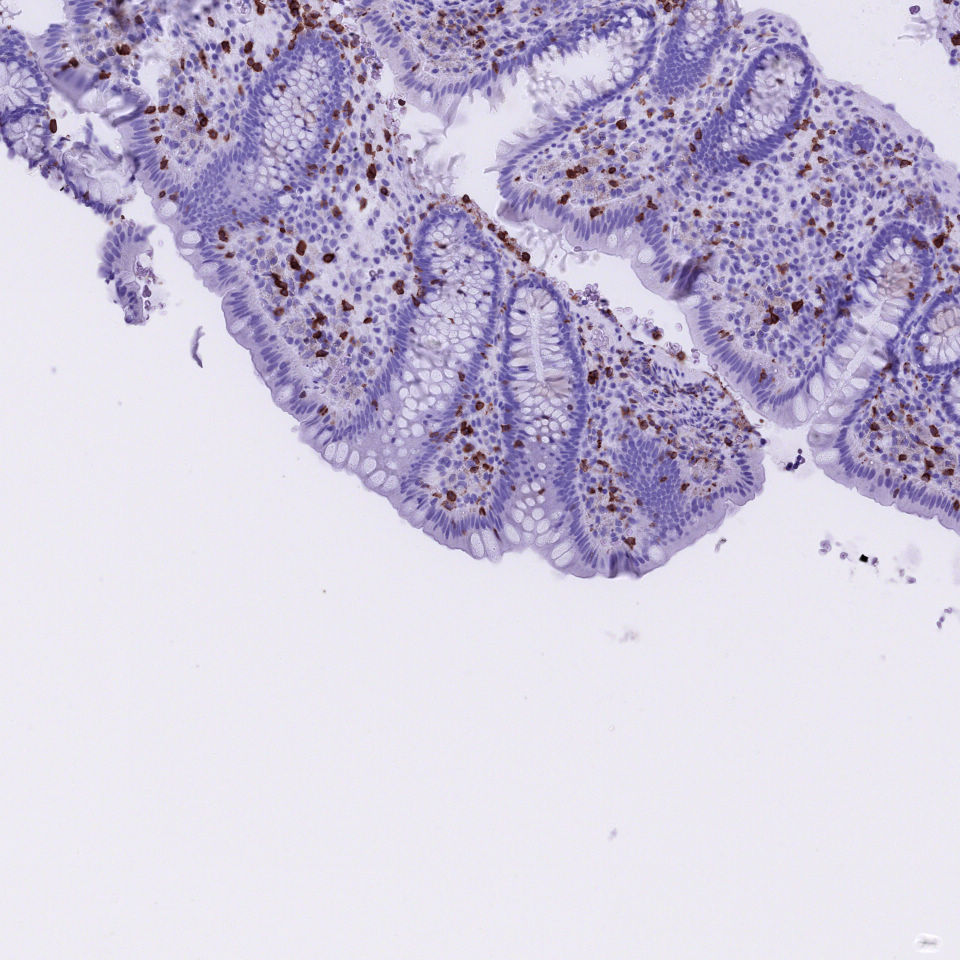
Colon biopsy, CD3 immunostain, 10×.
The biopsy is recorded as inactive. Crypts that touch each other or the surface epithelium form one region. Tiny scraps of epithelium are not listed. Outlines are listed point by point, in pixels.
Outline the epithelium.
(0, 46) (7, 154) (110, 226) (97, 272) (126, 323) (144, 320) (134, 264) (154, 230) (123, 213) (139, 187) (180, 258) (221, 299) (227, 333) (248, 352) (273, 403) (298, 422) (304, 444) (439, 545) (490, 562) (529, 549) (563, 575) (638, 580) (763, 492) (763, 448) (730, 449) (725, 476) (702, 489) (670, 446) (619, 418) (609, 429) (610, 454) (639, 532) (621, 544) (601, 542) (578, 486) (591, 403) (577, 330) (557, 285) (530, 273) (506, 299) (498, 369) (504, 457) (489, 499) (471, 509) (444, 504) (435, 469) (481, 383) (505, 284) (501, 255) (453, 203) (437, 204) (417, 229) (415, 290) (390, 315) (388, 354) (362, 397) (337, 408) (263, 310) (232, 245) (305, 201) (346, 124) (348, 65) (332, 35) (311, 29) (279, 49) (250, 90) (235, 137) (190, 169) (165, 151) (151, 96) (93, 71) (79, 53) (109, 0) (59, 0) (65, 20) (31, 39) (36, 57); excluding (52, 96) (57, 94) (68, 103) (72, 110) (78, 115) (90, 113) (97, 114) (106, 126) (112, 130) (115, 130) (119, 134) (119, 145) (121, 151) (116, 152) (108, 145) (102, 143) (94, 130) (90, 127) (86, 129) (84, 138) (82, 140) (75, 141) (68, 148) (62, 146) (56, 147) (54, 145) (54, 140) (58, 131) (58, 121) (52, 114) (52, 108) (50, 105) (50, 99)
(349, 0) (352, 20) (387, 64) (401, 97) (434, 115) (445, 129) (460, 118) (458, 107) (466, 96) (473, 103) (478, 92) (495, 107) (506, 99) (506, 82) (514, 87) (522, 70) (528, 76) (535, 125) (519, 130) (514, 141) (504, 140) (488, 169) (498, 175) (496, 189) (502, 199) (496, 213) (502, 221) (519, 227) (529, 244) (535, 238) (549, 242) (549, 255) (566, 243) (578, 251) (629, 259) (646, 290) (676, 304) (708, 367) (754, 413) (781, 429) (808, 427) (806, 444) (826, 477) (881, 506) (935, 519) (959, 537) (959, 497) (870, 457) (853, 436) (855, 423) (899, 367) (902, 336) (934, 282) (932, 246) (920, 227) (891, 219) (878, 231) (855, 279) (839, 295) (833, 337) (805, 374) (791, 382) (776, 363) (742, 347) (728, 321) (715, 263) (706, 256) (684, 259) (674, 249) (670, 218) (655, 197) (644, 193) (586, 209) (523, 178) (522, 168) (533, 155) (630, 91) (647, 72) (660, 41) (661, 60) (651, 80) (655, 96) (664, 103) (689, 98) (712, 74) (716, 55) (729, 36) (725, 0) (683, 0) (666, 31) (657, 14) (641, 5) (608, 6) (567, 23) (485, 71) (462, 77) (435, 76) (426, 69) (393, 18) (389, 0); excluding (612, 55) (609, 76) (604, 82) (585, 78) (580, 86) (574, 80) (566, 81) (560, 76) (552, 77) (550, 70) (539, 72) (535, 65) (536, 62) (542, 64) (547, 60) (553, 62) (556, 59) (565, 63) (568, 57) (580, 56) (583, 51) (588, 53) (598, 43) (604, 43)
(535, 3) (536, 8) (541, 13) (561, 13) (569, 9) (579, 0) (536, 0)
(798, 45) (784, 42) (758, 54) (730, 100) (697, 131) (691, 152) (707, 172) (744, 171) (793, 135) (815, 85) (814, 66)
(959, 282) (934, 299) (912, 338) (912, 355) (919, 368) (945, 376) (939, 401) (947, 420) (958, 426)
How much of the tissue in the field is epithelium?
About 50%.